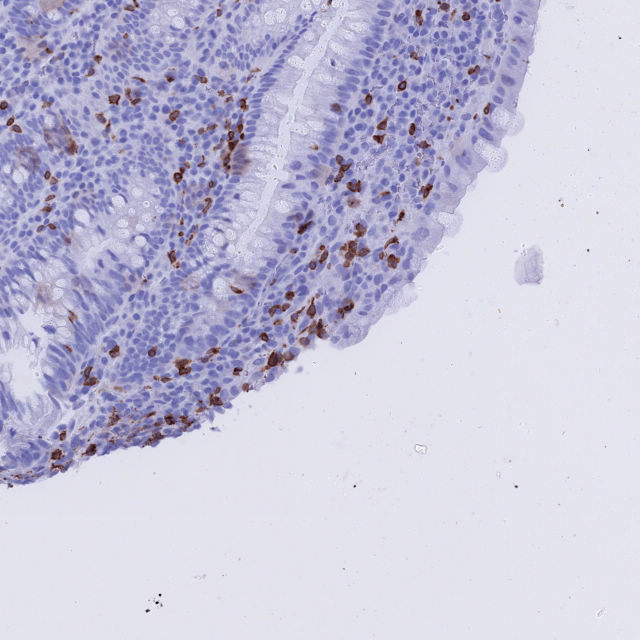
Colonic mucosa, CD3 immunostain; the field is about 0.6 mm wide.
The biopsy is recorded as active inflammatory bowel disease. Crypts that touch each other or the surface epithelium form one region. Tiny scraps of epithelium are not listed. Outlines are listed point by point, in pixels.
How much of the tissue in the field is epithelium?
About 50%.
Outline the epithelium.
60,112 36,113 0,142 0,241 29,212 54,166 71,148 71,133
7,21 17,35 31,45 71,22 87,0 13,0
219,0 131,0 99,50 92,99 104,102 178,65 196,26
399,0 246,0 226,24 213,60 224,72 260,73 244,131 115,384 139,386 215,349 256,307 321,193
543,0 512,1 508,49 477,122 446,162 428,200 412,216 411,234 399,266 372,286 364,301 341,322 329,339 332,348 344,349 362,341 384,315 394,314 411,303 406,292 415,287 427,256 449,234 452,226 447,219 456,215 478,175 491,167 489,153 502,149 502,140 515,126 519,95 535,50
167,134 146,132 101,189 71,203 0,271 0,355 31,346 44,354 44,392 18,398 0,365 0,442 11,468 42,456 79,364 176,231